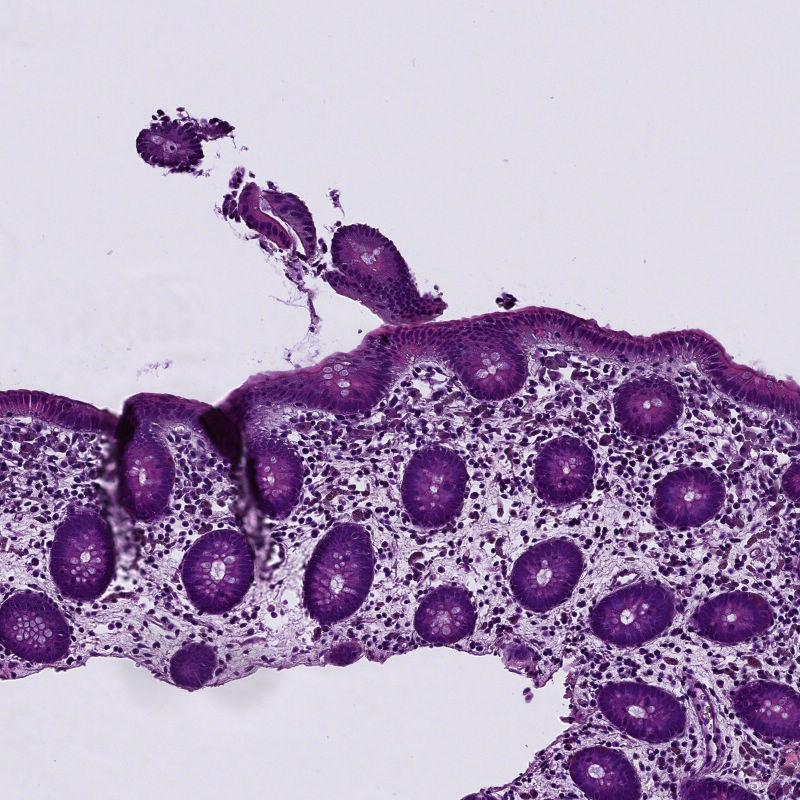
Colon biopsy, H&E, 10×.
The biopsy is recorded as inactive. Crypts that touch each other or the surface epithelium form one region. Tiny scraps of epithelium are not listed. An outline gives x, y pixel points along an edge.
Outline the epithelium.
(233, 128) (218, 118) (203, 125) (168, 120) (142, 131) (136, 145) (142, 158) (153, 166) (184, 172) (204, 157) (203, 142) (225, 137)
(0, 390) (0, 418) (32, 418) (74, 432) (117, 438) (117, 499) (131, 517) (143, 522) (165, 513) (176, 472) (161, 435) (165, 428) (192, 429) (218, 450) (231, 445) (234, 438) (242, 438) (247, 447) (248, 502) (267, 516) (282, 518) (299, 501) (304, 470) (301, 458) (269, 435) (268, 420) (286, 409) (343, 415) (366, 412) (417, 361) (442, 365) (474, 397) (488, 402) (510, 397) (522, 388) (529, 373) (530, 351) (537, 344) (574, 347) (625, 364) (695, 364) (738, 403) (779, 416) (799, 429) (799, 386) (735, 362) (716, 339) (701, 330) (632, 335) (542, 306) (434, 322) (442, 304) (418, 289) (395, 245) (364, 224) (345, 226) (334, 235) (333, 269) (326, 274) (336, 292) (367, 306) (385, 323) (351, 352) (338, 352) (305, 369) (259, 374) (216, 406) (173, 394) (141, 393) (116, 415) (44, 391)
(224, 197) (220, 211) (223, 216) (243, 221) (296, 258) (309, 261) (314, 257) (317, 231) (307, 206) (297, 196) (249, 183) (239, 193) (234, 191)
(660, 377) (627, 382) (616, 395) (615, 415) (628, 433) (644, 439) (658, 437) (680, 419) (683, 400) (676, 387)
(80, 511) (70, 516) (56, 533) (50, 573) (64, 596) (90, 601) (98, 598) (113, 580) (119, 554) (108, 525) (98, 515)
(437, 445) (414, 455) (401, 488) (404, 507) (414, 523) (425, 529) (454, 520) (467, 493) (465, 463) (454, 451)
(571, 437) (548, 443) (540, 453) (534, 469) (534, 481) (539, 492) (547, 501) (559, 507) (584, 497) (594, 484) (594, 456) (582, 443)
(700, 467) (671, 472) (656, 488) (654, 506) (660, 519) (679, 529) (696, 527) (712, 519) (726, 496) (720, 478)
(799, 461) (794, 463) (782, 478) (782, 487) (787, 496) (799, 504)
(6, 601) (0, 608) (0, 642) (8, 651) (26, 661) (45, 665) (67, 654) (71, 631) (49, 598) (22, 592)
(231, 529) (216, 530) (202, 537) (182, 564) (182, 580) (191, 603) (208, 615) (219, 615) (239, 605) (255, 578) (254, 548) (247, 538)
(356, 524) (346, 523) (331, 530) (306, 567) (303, 599) (311, 616) (320, 623) (332, 625) (350, 617) (370, 591) (375, 554) (369, 535)
(456, 586) (443, 585) (421, 601) (414, 616) (414, 626) (425, 641) (445, 646) (474, 631) (478, 616) (468, 593)
(563, 538) (533, 546) (515, 563) (510, 587) (517, 601) (538, 613) (553, 610) (568, 600) (576, 588) (585, 560) (579, 548)
(673, 595) (649, 582) (627, 586) (596, 606) (590, 626) (600, 640) (620, 648) (646, 644) (671, 625) (676, 611)
(773, 612) (761, 596) (736, 591) (709, 600) (698, 610) (694, 622) (702, 636) (732, 646) (766, 631) (773, 622)
(203, 643) (191, 643) (173, 657) (170, 663) (170, 674) (177, 685) (196, 690) (211, 679) (216, 667) (216, 654)
(361, 650) (350, 644) (342, 644) (331, 651) (329, 659) (334, 664) (344, 666) (352, 663) (359, 656)
(572, 758) (571, 778) (590, 798) (639, 799) (642, 786) (638, 774) (619, 751) (593, 746) (582, 749)
(598, 695) (598, 706) (607, 720) (636, 739) (664, 743) (685, 730) (684, 707) (660, 687) (643, 682) (615, 682)
(733, 696) (732, 706) (748, 727) (775, 739) (799, 741) (799, 693) (776, 682) (758, 681)
(682, 789) (683, 799) (759, 799) (741, 786) (718, 779) (691, 780)
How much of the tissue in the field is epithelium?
About 40%.